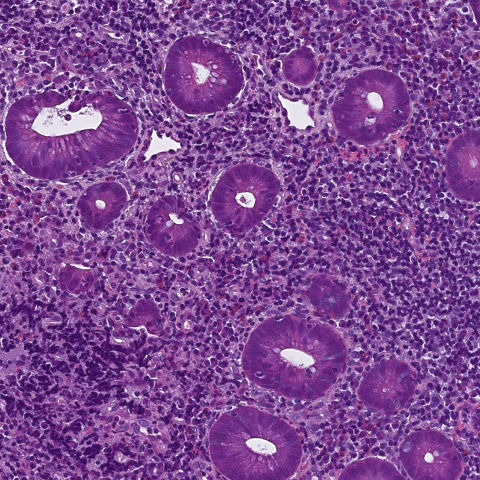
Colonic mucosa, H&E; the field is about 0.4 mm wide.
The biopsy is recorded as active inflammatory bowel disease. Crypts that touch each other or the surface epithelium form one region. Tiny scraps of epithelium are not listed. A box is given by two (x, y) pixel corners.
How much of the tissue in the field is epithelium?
About 20%.
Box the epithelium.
(6, 90)-(139, 181)
(164, 36)-(244, 115)
(283, 47)-(319, 85)
(332, 69)-(412, 145)
(78, 182)-(127, 231)
(146, 196)-(202, 256)
(211, 164)-(279, 234)
(445, 131)-(479, 200)
(59, 267)-(96, 292)
(124, 299)-(164, 335)
(243, 316)-(348, 401)
(307, 276)-(350, 317)
(359, 361)-(417, 413)
(209, 407)-(303, 479)
(339, 459)-(406, 479)
(400, 429)-(462, 479)